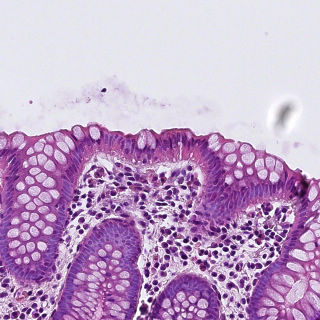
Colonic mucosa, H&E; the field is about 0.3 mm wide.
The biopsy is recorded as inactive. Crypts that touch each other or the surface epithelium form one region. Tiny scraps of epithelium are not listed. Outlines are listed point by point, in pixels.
Epithelium makes up about 60% of the tissue, in 3 regions, 3 cut by the border.
Epithelium:
0,133 0,257 20,283 50,278 78,179 95,157 147,166 193,163 203,177 202,209 212,221 233,220 264,203 293,208 292,229 280,256 259,276 248,319 319,319 319,178 245,142 188,128 125,133 90,123 39,135
131,220 105,220 83,239 51,319 134,318 142,288 143,242
220,297 206,279 184,273 159,294 148,319 220,319